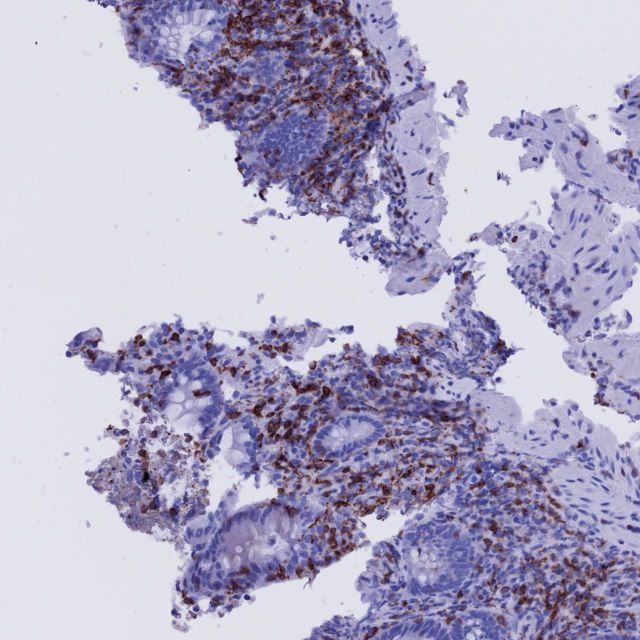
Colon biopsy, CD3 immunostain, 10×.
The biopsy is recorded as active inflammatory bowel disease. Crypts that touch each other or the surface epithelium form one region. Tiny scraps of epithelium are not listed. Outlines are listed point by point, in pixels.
Epithelium makes up about 15% of the tissue, in 8 regions, 2 cut by the border.
Epithelium:
(127, 39) (138, 63) (171, 68) (217, 52) (224, 43) (228, 9) (219, 0) (160, 0) (137, 19)
(316, 112) (292, 111) (271, 127) (258, 147) (265, 169) (286, 176) (304, 171) (316, 162) (327, 133) (326, 121)
(104, 333) (97, 327) (83, 330) (71, 340) (68, 345) (68, 351) (74, 355) (82, 351) (95, 350) (104, 340)
(173, 366) (160, 381) (158, 409) (166, 417) (172, 415) (176, 422) (183, 421) (187, 429) (199, 436) (210, 434) (207, 456) (216, 459) (224, 455) (229, 466) (246, 481) (254, 479) (264, 447) (262, 432) (254, 419) (241, 411) (218, 419) (223, 407) (220, 381) (199, 357) (194, 356)
(323, 521) (311, 503) (290, 497) (234, 513) (191, 564) (191, 589) (238, 593) (305, 576) (325, 546)
(385, 423) (364, 414) (333, 418) (317, 432) (312, 450) (327, 460) (353, 455) (374, 445) (383, 435)
(510, 627) (496, 613) (471, 611) (446, 625) (425, 618) (393, 622) (371, 639) (510, 639)
(401, 536) (407, 586) (415, 595) (443, 593) (458, 587) (471, 573) (498, 571) (477, 554) (470, 540) (454, 525) (426, 521) (408, 527)